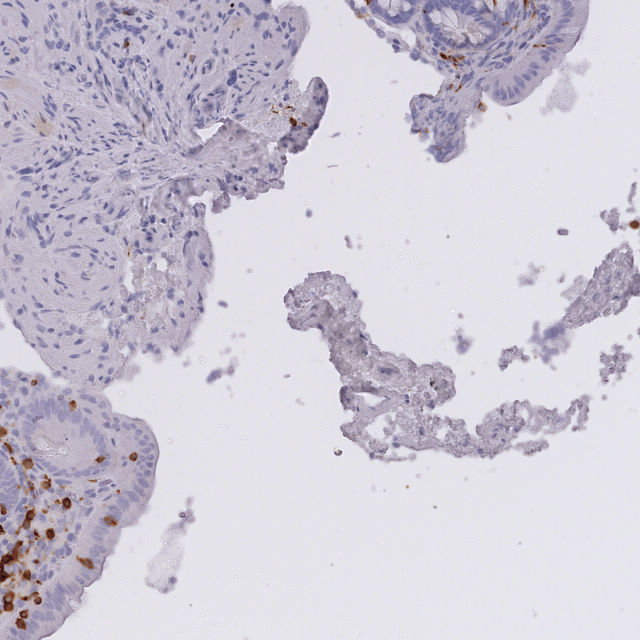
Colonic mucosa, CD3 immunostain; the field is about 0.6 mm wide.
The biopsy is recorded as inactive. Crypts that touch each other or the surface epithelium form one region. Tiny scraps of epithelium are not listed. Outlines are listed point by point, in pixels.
Epithelium:
(363, 0) (373, 16) (391, 27) (407, 25) (420, 13) (434, 46) (454, 53) (490, 48) (522, 7) (522, 0)
(591, 0) (550, 0) (551, 22) (531, 49) (510, 68) (483, 75) (473, 85) (474, 91) (501, 107) (527, 99) (581, 42)
(0, 446) (0, 518) (9, 515) (19, 505) (23, 487) (19, 481) (17, 473) (10, 462) (9, 458)
(143, 418) (111, 412) (95, 419) (72, 398) (55, 394) (34, 396) (23, 406) (23, 447) (38, 468) (66, 481) (110, 475) (117, 488) (93, 515) (66, 569) (31, 609) (0, 631) (0, 639) (45, 639) (77, 613) (86, 589) (102, 579) (122, 531) (136, 526) (149, 511) (159, 442)
Epithelium makes up about 15% of the tissue, in 4 regions, 4 cut by the border.